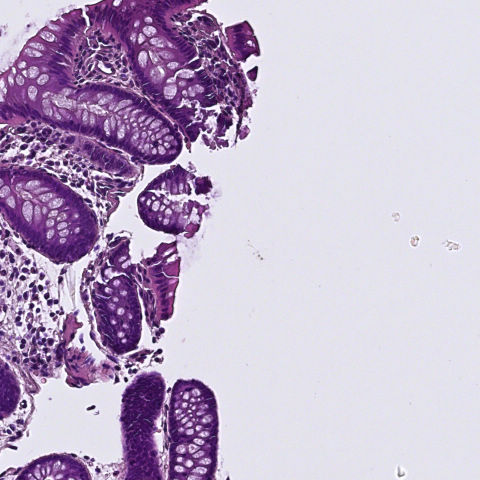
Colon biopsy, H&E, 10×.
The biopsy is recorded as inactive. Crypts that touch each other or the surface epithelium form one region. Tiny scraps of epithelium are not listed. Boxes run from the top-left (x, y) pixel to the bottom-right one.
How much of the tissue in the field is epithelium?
About 55%.
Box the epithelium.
(0, 0) to (218, 165)
(226, 20) to (260, 63)
(0, 166) to (99, 264)
(82, 143) to (134, 178)
(93, 245) to (143, 355)
(137, 166) to (210, 235)
(147, 246) to (181, 321)
(0, 357) to (21, 419)
(120, 372) to (220, 479)
(17, 453) to (92, 479)